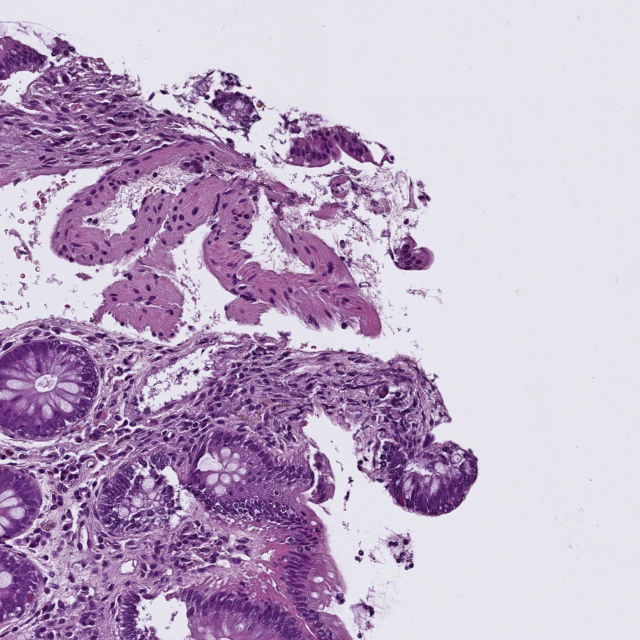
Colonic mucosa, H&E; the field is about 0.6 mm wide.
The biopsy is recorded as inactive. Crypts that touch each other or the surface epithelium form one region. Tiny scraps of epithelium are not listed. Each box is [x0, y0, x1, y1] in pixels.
Epithelium:
[0, 37, 48, 82]
[211, 90, 261, 137]
[285, 126, 373, 168]
[395, 235, 433, 271]
[0, 338, 100, 441]
[0, 465, 43, 543]
[96, 428, 353, 639]
[377, 423, 479, 517]
[0, 548, 43, 626]
Epithelium makes up about 25% of the tissue, in 9 regions, 5 cut by the border.